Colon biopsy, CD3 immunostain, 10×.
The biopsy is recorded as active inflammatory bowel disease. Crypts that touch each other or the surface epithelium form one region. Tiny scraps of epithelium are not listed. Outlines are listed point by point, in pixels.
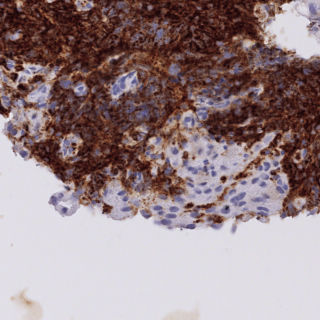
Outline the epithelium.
There is no epithelium in this field.